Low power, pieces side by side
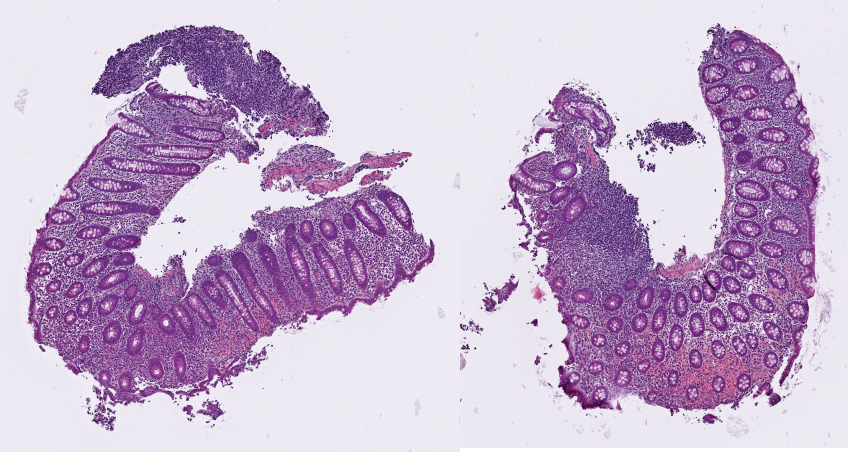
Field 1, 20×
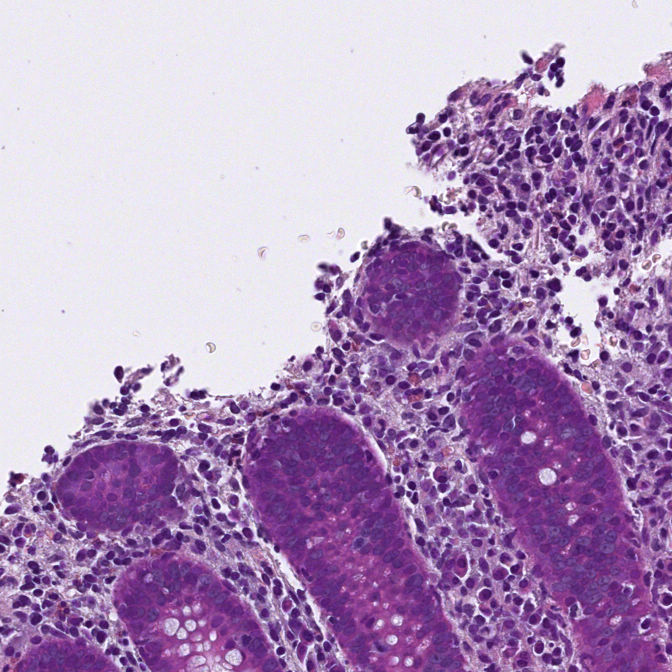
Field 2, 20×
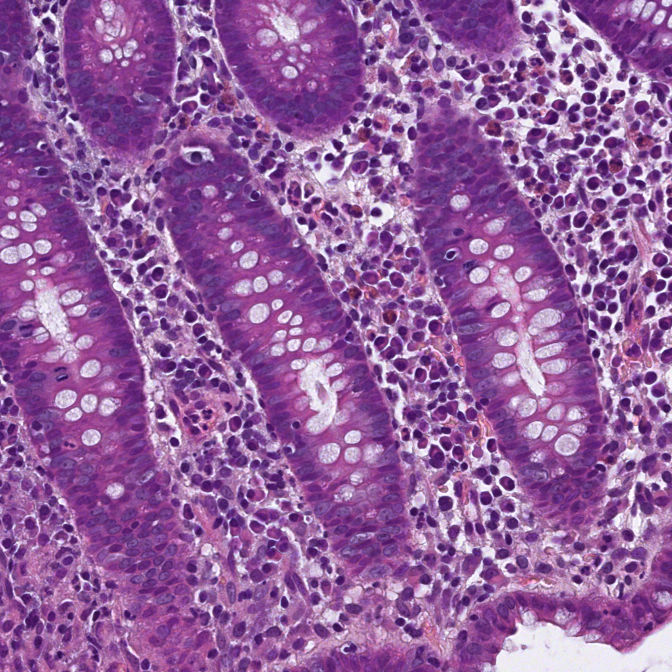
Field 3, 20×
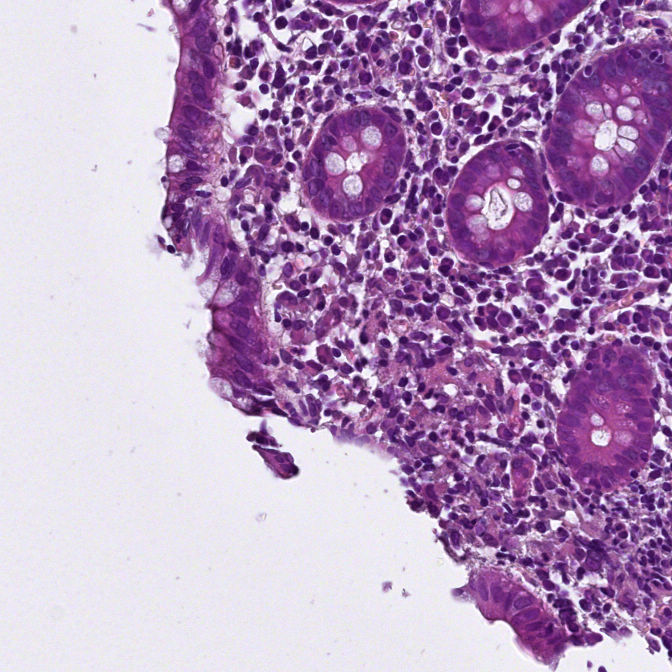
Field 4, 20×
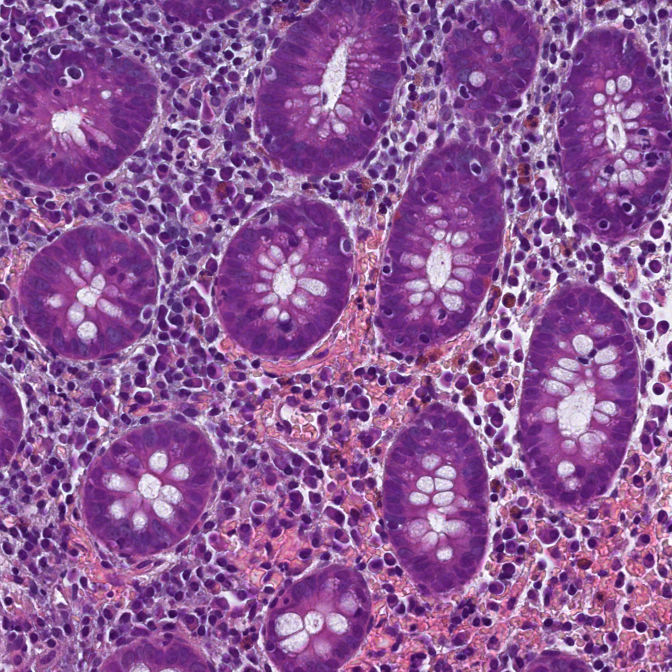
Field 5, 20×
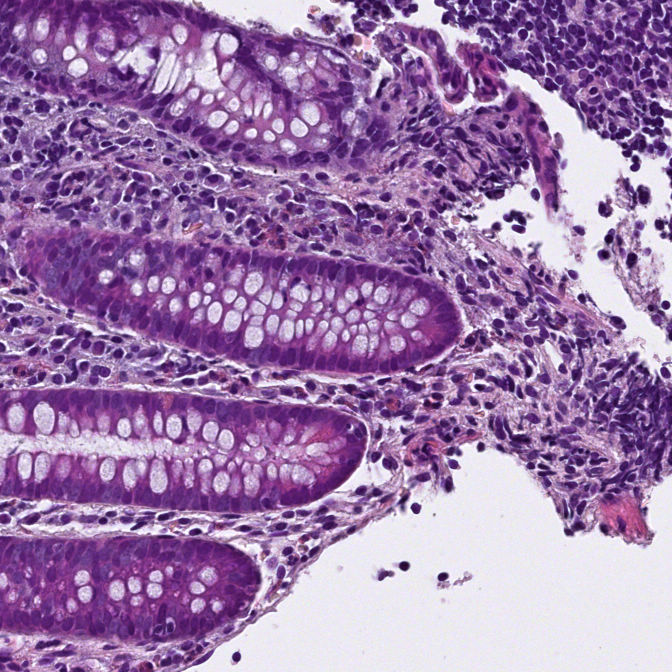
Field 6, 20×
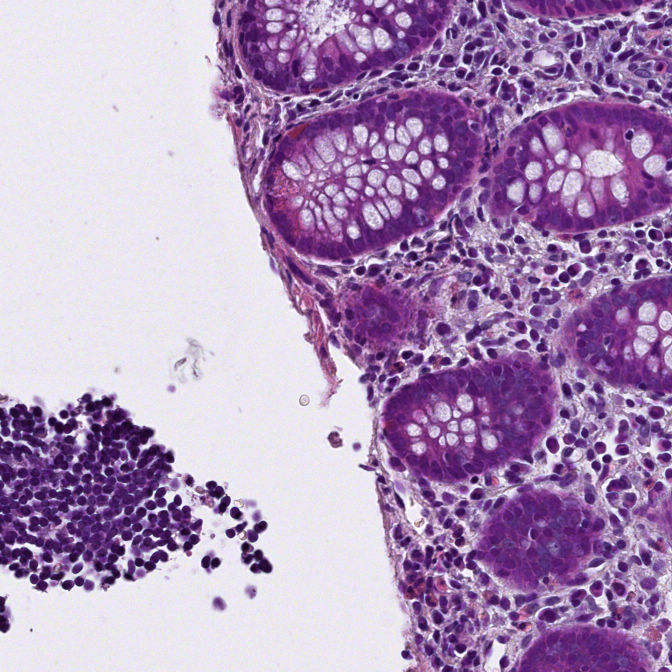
Colon biopsy, hematoxylin and eosin, low and high power.
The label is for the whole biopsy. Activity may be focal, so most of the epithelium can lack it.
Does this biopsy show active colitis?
Colonic mucosa with active inflammation (intraepithelial neutrophils), in inflammatory bowel disease.